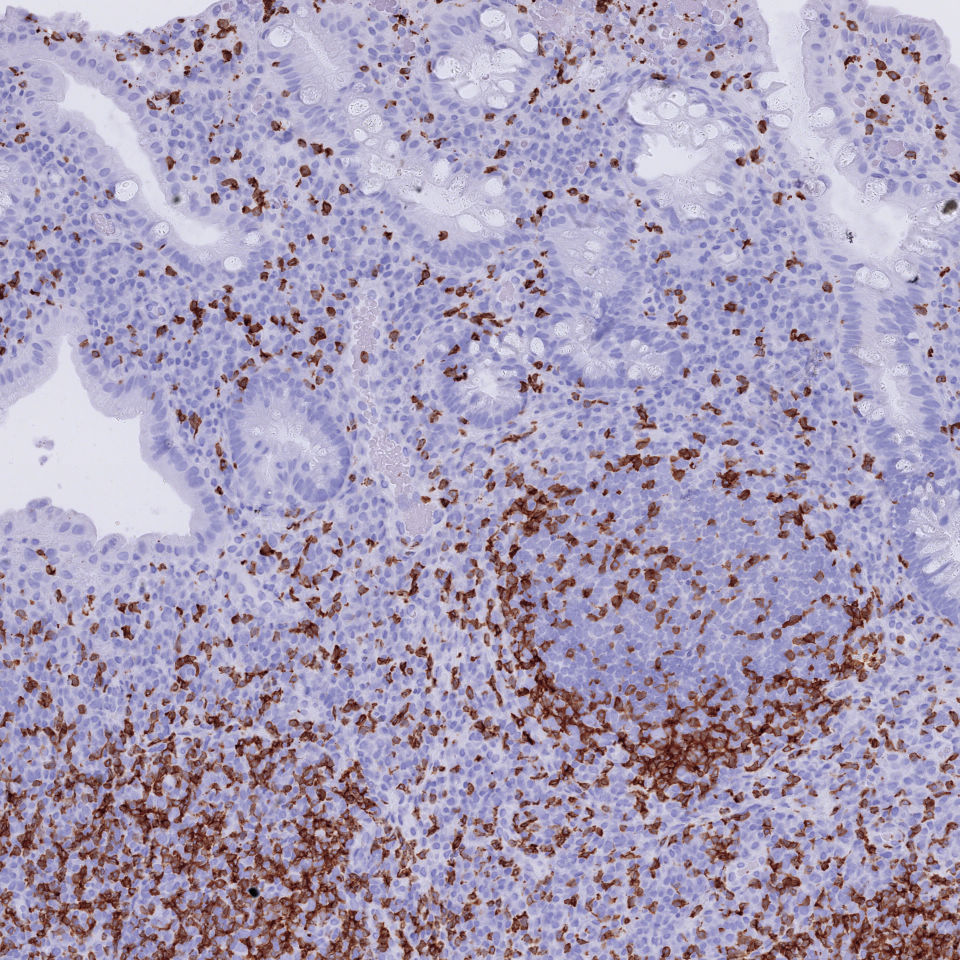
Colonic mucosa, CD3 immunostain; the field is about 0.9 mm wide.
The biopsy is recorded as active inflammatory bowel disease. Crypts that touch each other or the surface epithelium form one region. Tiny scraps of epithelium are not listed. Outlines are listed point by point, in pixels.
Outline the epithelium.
9,9 0,47 20,65 35,135 84,156 138,244 210,287 245,288 265,275 276,243 256,219 214,207 182,181 158,112 134,78 95,47 55,37 35,13; excluding 69,76 79,85 98,90 127,115 139,146 170,204 177,206 182,203 185,214 213,227 220,234 213,243 198,245 185,241 173,223 151,206 143,193 140,177 125,165 117,150 106,143 91,120 80,111 68,110 59,105 65,100
258,34 256,57 307,137 331,151 349,189 404,244 459,274 527,245 545,263 546,295 527,317 424,333 439,402 456,422 482,432 526,414 532,373 542,368 598,392 653,390 684,372 675,335 639,316 642,208 586,194 533,207 498,166 428,143 375,81 349,15 299,7
520,0 479,0 437,19 425,64 427,93 456,122 495,121 526,98 541,74 551,41
735,0 756,111 652,65 611,69 599,106 625,134 624,169 639,198 681,235 717,226 760,141 831,269 837,359 877,459 899,562 921,600 959,628 959,463 917,357 929,297 959,246 950,41 935,20 893,7 808,0 802,94 775,106 767,99 787,85 759,84 779,71 757,0; excluding 637,172 639,164 636,159 643,154 647,156 650,154 648,150 650,146 645,140 646,135 651,138 655,145 657,144 657,136 661,134 668,139 673,147 683,146 685,150 693,152 700,151 704,156 704,158 690,168 688,173 684,176 680,174 671,175 663,173 653,178 646,178 640,176; excluding 800,117 805,130 798,135 821,139 819,153 832,160 840,175 847,177 860,192 876,196 879,202 896,206 907,214 911,222 894,259 865,257 850,246 851,234 841,228 832,210 830,194 833,182 825,169 827,163 812,155 809,146 804,144 801,150 791,139; excluding 634,94 639,93 646,102 642,107 643,111 652,112 656,116 658,122 655,125 643,124 634,119 629,111 629,101 633,98; excluding 837,19 918,54 922,76 949,119 950,178 902,176 869,149 834,83
0,148 1,239 22,216 26,199 37,188 37,179 32,166 22,157
38,311 29,324 27,352 21,360 0,371 0,424 8,415 8,409 33,393 53,371 59,344 65,337 93,407 117,420 139,418 141,455 190,508 189,530 183,535 148,532 130,541 114,534 98,541 97,529 89,518 40,498 15,515 0,514 0,533 17,533 32,527 47,530 68,542 85,561 106,574 119,573 148,559 193,560 207,556 226,530 225,512 201,468 182,450 161,384 148,373 124,375 107,357 99,355 92,335 92,321 84,313 67,306
236,380 224,434 249,493 271,502 292,492 312,506 334,500 354,466 353,445 334,407 282,365 266,364
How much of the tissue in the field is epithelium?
About 25%.